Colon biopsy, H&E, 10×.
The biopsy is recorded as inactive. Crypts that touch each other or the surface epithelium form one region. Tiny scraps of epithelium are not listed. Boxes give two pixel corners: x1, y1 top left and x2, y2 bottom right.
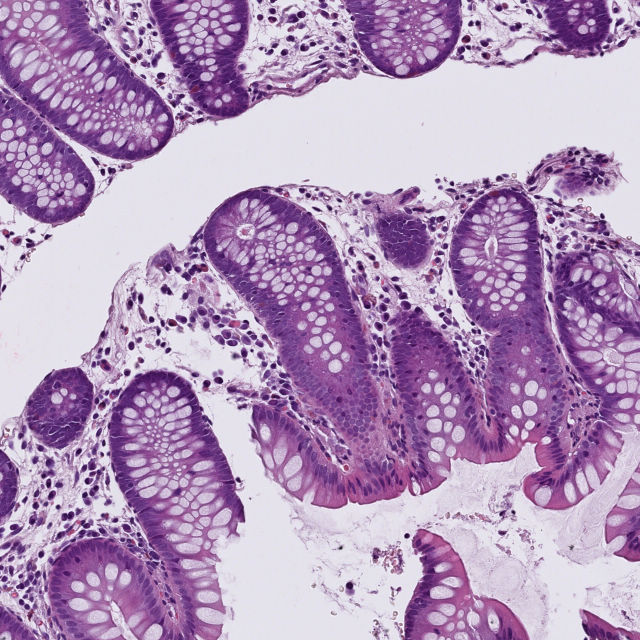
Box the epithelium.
x1=0 y1=92 x2=96 y2=224
x1=0 y1=0 x2=176 y2=162
x1=150 y1=0 x2=251 y2=120
x1=341 y1=0 x2=463 y2=80
x1=530 y1=0 x2=612 y2=52
x1=203 y1=188 x2=639 y2=511
x1=375 y1=211 x2=431 y2=270
x1=26 y1=366 x2=94 y2=450
x1=48 y1=370 x2=246 y2=639
x1=0 y1=449 x2=19 y2=525
x1=604 y1=460 x2=639 y2=562
x1=0 y1=605 x2=37 y2=639
x1=403 y1=529 x2=530 y2=639
x1=581 y1=610 x2=639 y2=639
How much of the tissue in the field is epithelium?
About 60%.